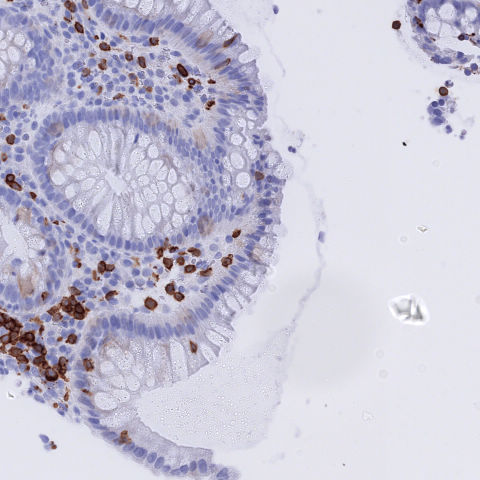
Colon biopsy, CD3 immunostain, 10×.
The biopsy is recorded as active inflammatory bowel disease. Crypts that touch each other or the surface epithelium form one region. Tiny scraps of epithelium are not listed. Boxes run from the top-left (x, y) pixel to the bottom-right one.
Epithelium:
(0, 7) to (58, 106)
(28, 0) to (290, 479)
(411, 0) to (479, 65)
(0, 184) to (68, 312)
Epithelium makes up about 65% of the tissue, in 4 regions, 4 cut by the border.